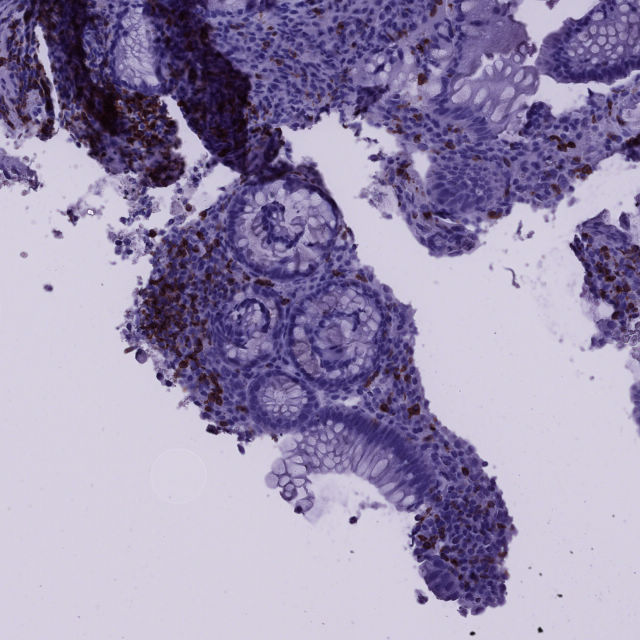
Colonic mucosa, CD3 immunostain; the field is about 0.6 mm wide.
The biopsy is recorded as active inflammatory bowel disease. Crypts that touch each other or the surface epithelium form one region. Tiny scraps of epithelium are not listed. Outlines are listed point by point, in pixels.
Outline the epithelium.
131,2 117,14 103,68 116,86 151,96 166,84 163,25 152,6
194,11 200,18 233,19 253,15 267,0 207,0 199,3
346,75 456,124 473,142 492,141 515,124 543,75 558,83 611,83 638,70 639,0 596,0 550,33 532,63 527,33 514,16 521,0 443,0 392,46 364,52
639,75 632,82 616,116 621,127 639,137
274,166 259,171 233,194 227,213 228,246 258,276 301,282 314,276 335,250 344,219 323,186
429,170 431,198 453,215 483,211 497,199 509,179 504,164 495,159 448,156
639,193 634,200 635,210 632,213 621,214 618,225 614,225 609,220 608,212 603,209 585,222 586,231 608,246 618,244 639,246
256,283 244,284 222,304 210,329 215,354 222,362 242,370 259,367 280,348 282,297 275,289
326,281 296,304 286,329 285,353 303,379 272,370 249,387 255,423 286,437 264,482 304,516 316,505 310,489 316,477 367,481 397,510 415,516 411,546 426,584 441,600 465,604 464,581 441,555 448,512 424,452 358,409 320,405 318,393 352,392 373,377 388,352 390,325 376,289 356,279
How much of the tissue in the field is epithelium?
About 35%.